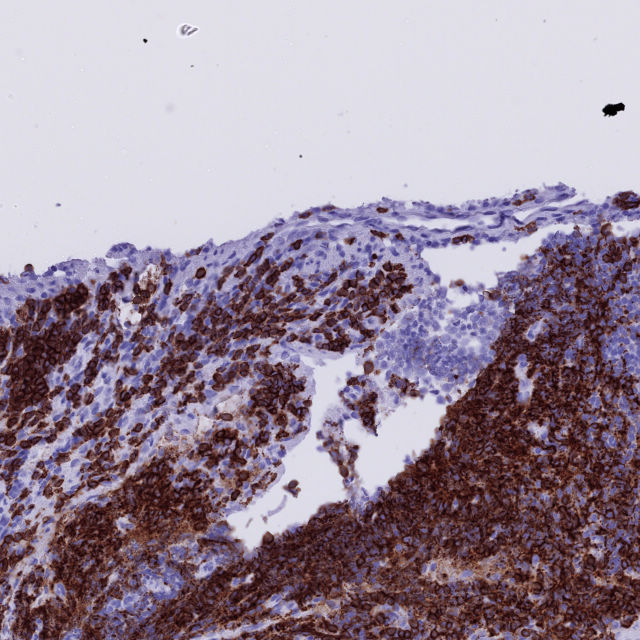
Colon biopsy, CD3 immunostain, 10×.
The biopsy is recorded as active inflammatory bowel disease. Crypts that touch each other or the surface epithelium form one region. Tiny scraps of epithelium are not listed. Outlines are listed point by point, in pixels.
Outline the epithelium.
There is no epithelium in this field.